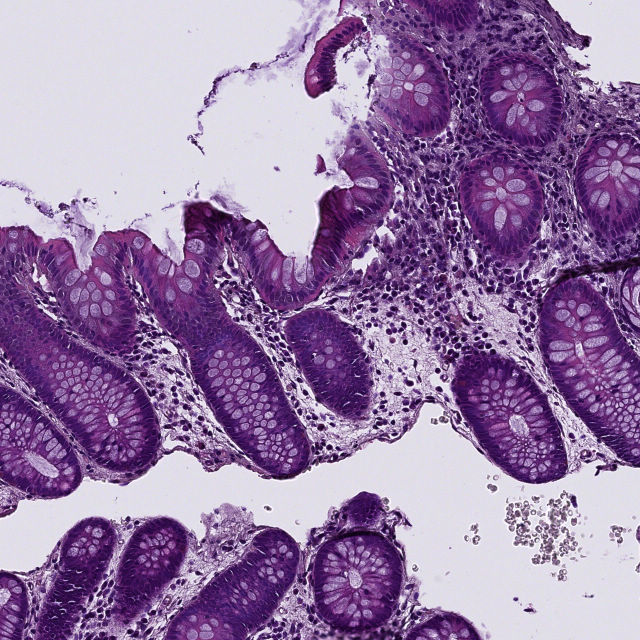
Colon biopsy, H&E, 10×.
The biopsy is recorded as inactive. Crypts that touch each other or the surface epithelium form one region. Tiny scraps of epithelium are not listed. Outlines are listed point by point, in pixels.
Epithelium makes up about 55% of the tissue, in 17 regions, 11 cut by the border.
Epithelium:
340,0 338,13 342,19 316,44 304,73 309,96 317,98 330,91 337,78 340,53 355,39 373,32 386,39 391,62 390,80 374,94 377,113 394,127 419,137 440,133 450,122 452,107 445,76 431,53 378,16 376,0
403,0 432,25 455,34 471,29 483,13 481,0
500,52 484,69 480,81 488,122 503,138 519,146 547,147 558,139 565,125 562,90 555,76 535,57
363,134 350,131 341,143 338,163 350,185 322,199 320,227 301,268 262,222 206,203 186,210 179,262 144,233 125,229 103,234 82,267 67,240 45,239 26,226 0,226 0,347 93,462 115,473 143,471 157,458 160,423 131,375 74,341 28,292 34,274 47,280 76,332 118,352 132,345 137,331 127,285 132,272 161,325 188,353 192,374 229,437 278,479 306,470 311,445 270,359 227,311 216,270 232,252 260,295 281,310 303,306 340,275 394,194 386,162
491,153 464,171 459,198 488,249 503,259 519,259 541,228 544,192 528,165 506,154
622,130 592,139 574,173 574,189 588,222 597,234 610,240 629,233 639,222 639,142
293,317 286,338 318,400 349,421 364,419 374,382 369,359 350,327 321,309
467,355 457,367 453,391 490,459 516,480 530,485 563,478 569,466 568,454 545,393 508,358 489,352
562,276 539,309 543,362 589,430 639,469 639,357 603,298 585,281
639,258 623,275 619,288 623,315 639,337
0,384 0,477 36,498 72,494 82,480 82,466 71,445 31,402
366,492 345,507 350,526 317,553 311,584 321,617 351,636 366,634 388,621 399,602 405,575 401,554 377,530 382,504
0,571 0,639 22,639 30,608 28,590 17,575
104,519 84,519 64,539 60,570 45,598 36,639 70,639 84,603 103,578 118,539 113,526
175,520 167,517 149,520 134,533 118,569 113,610 120,622 130,622 148,609 179,573 189,547 189,535
297,542 277,528 260,533 239,562 177,614 164,639 247,639 292,586 301,559
482,639 468,620 452,612 444,612 416,626 406,639